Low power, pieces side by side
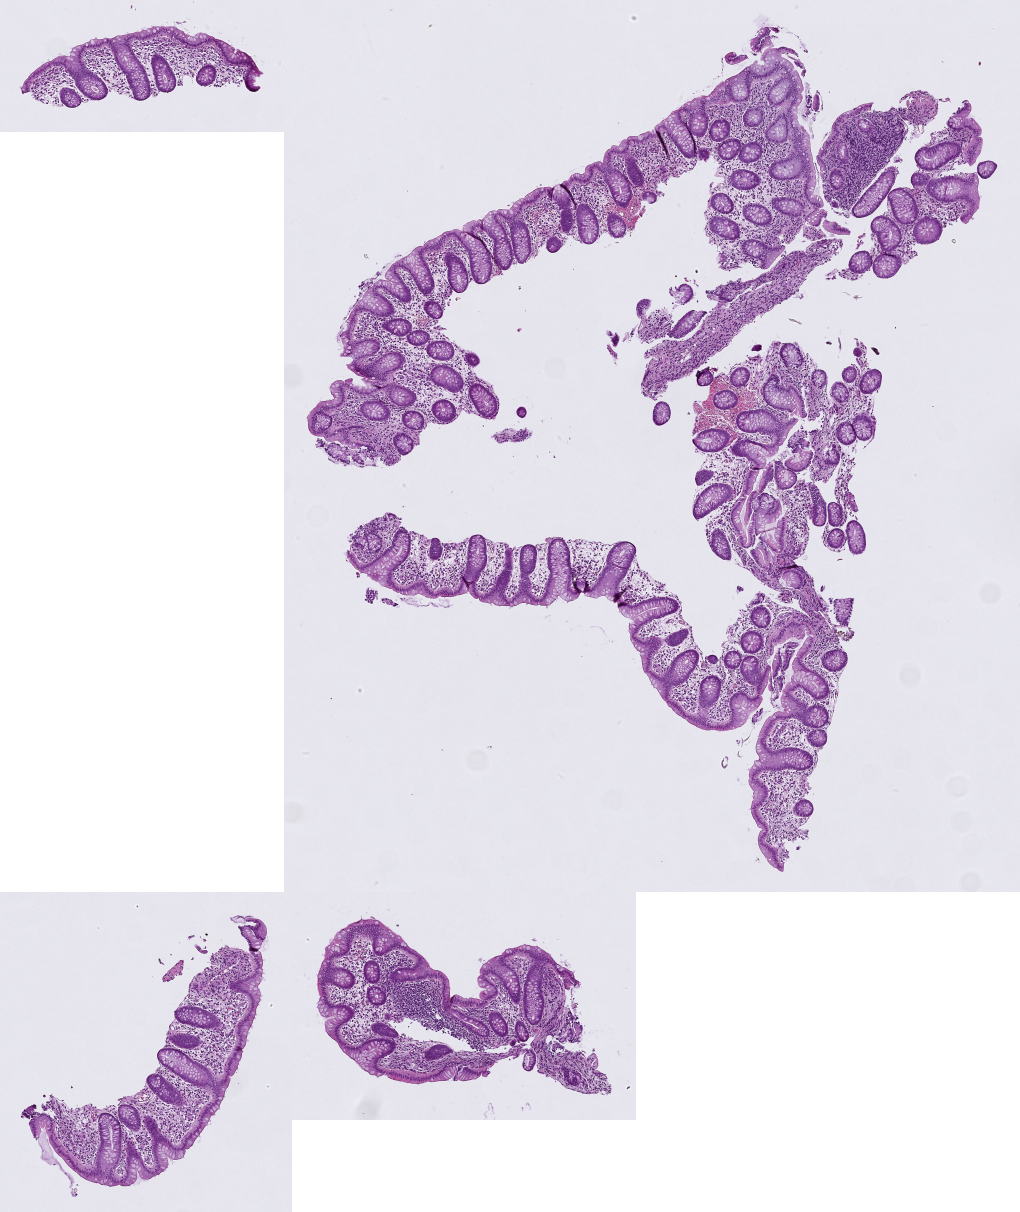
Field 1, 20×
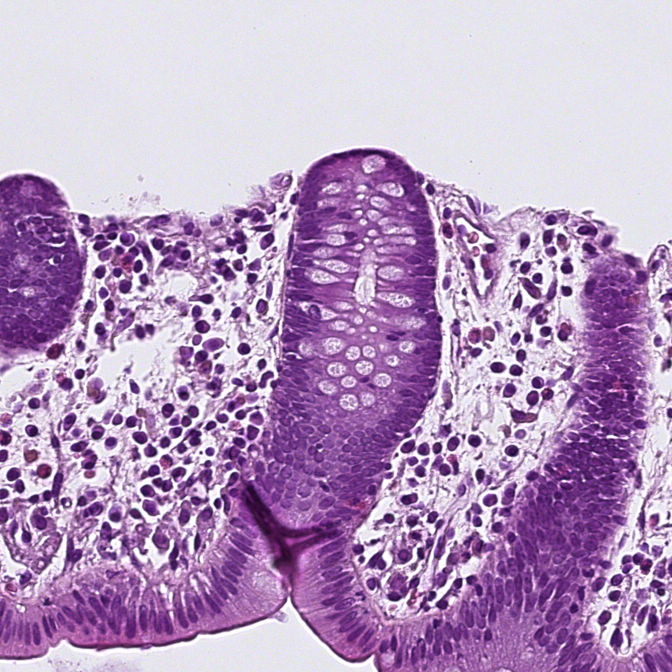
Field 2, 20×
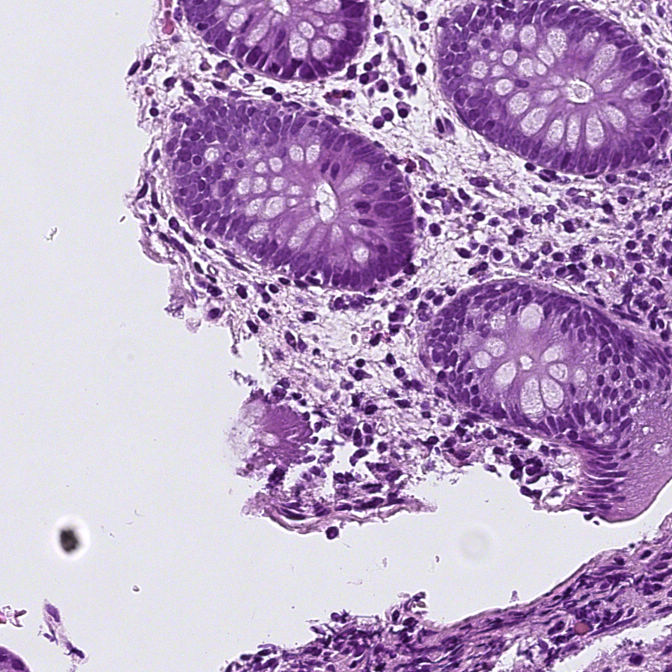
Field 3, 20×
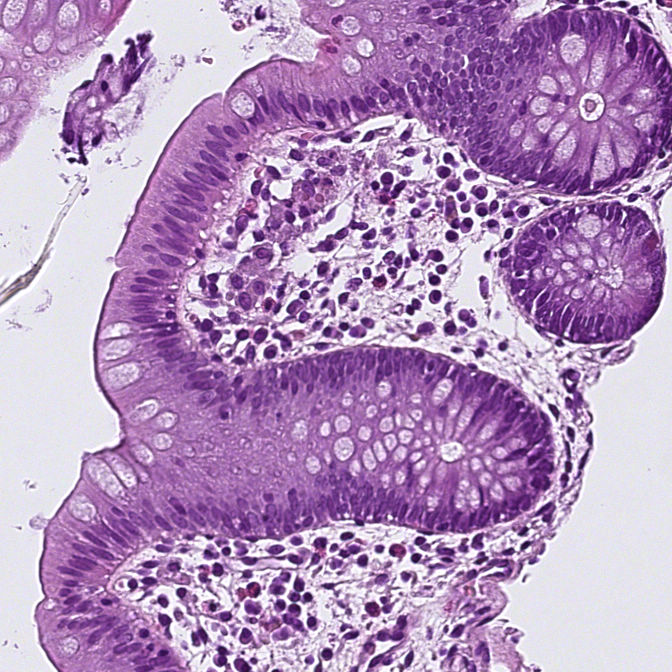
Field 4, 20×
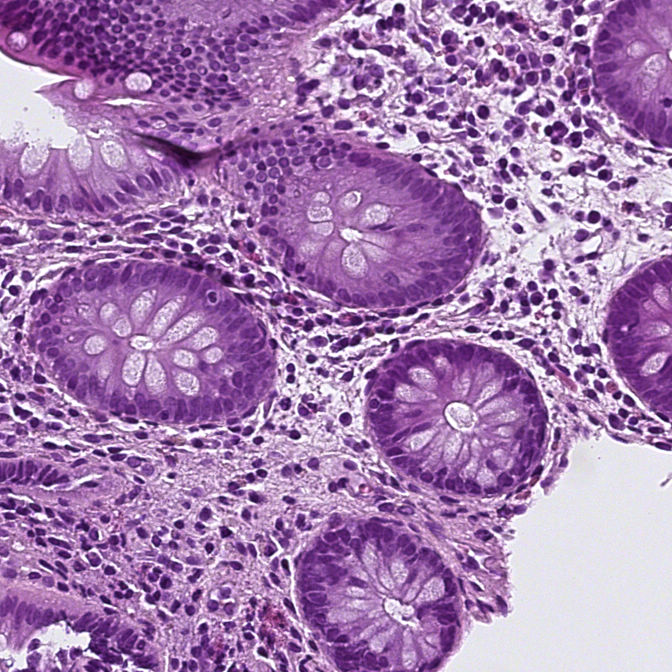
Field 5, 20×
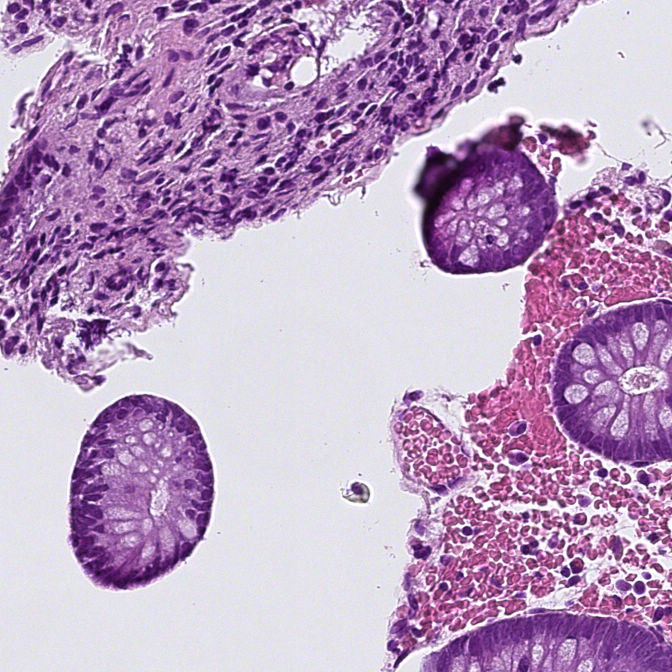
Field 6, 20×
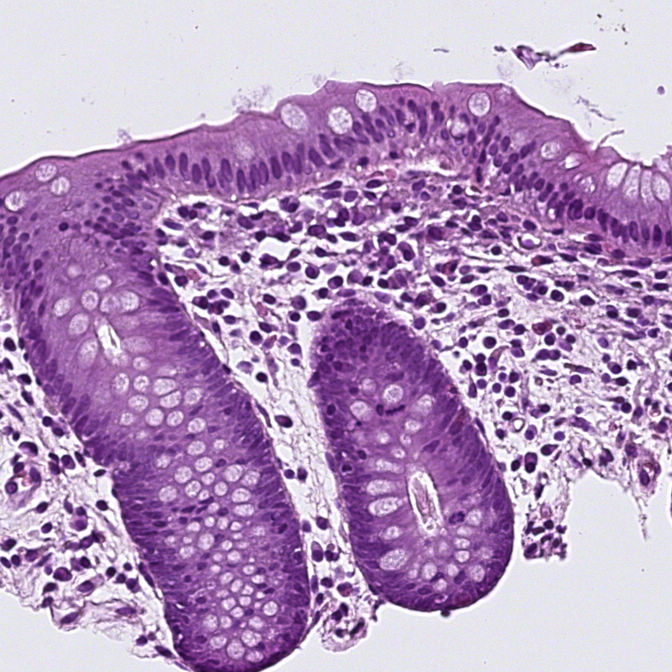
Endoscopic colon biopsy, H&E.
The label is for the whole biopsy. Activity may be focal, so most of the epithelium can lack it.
No active colitis: no neutrophils within the epithelium.